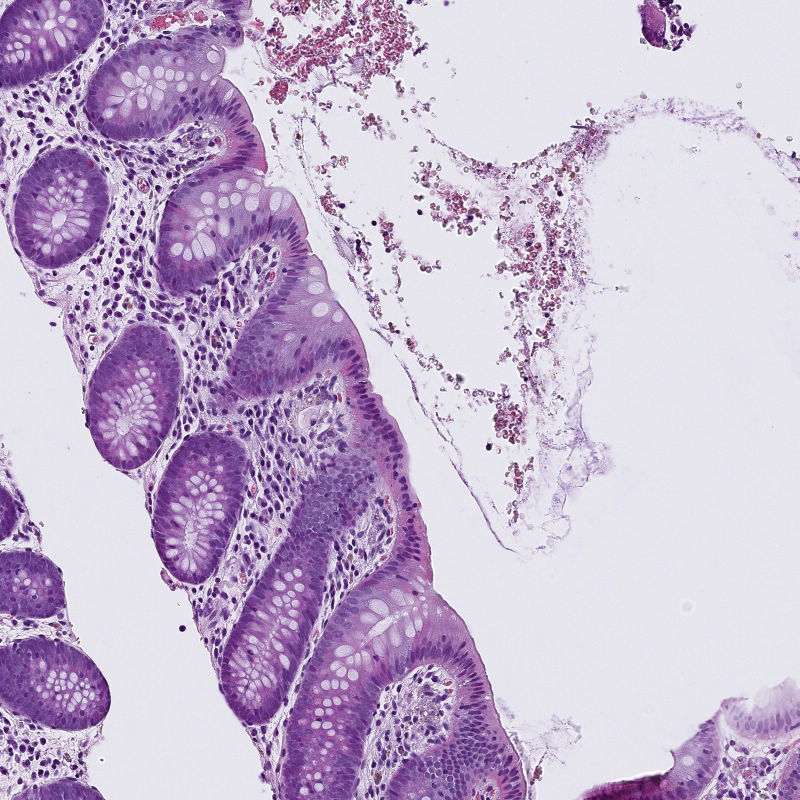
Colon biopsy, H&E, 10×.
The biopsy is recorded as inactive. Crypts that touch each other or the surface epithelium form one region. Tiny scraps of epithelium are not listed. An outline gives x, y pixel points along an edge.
Epithelium makes up about 50% of the tissue, in 12 regions, 9 cut by the border.
Epithelium:
(0, 87) (27, 85) (83, 54) (103, 25) (100, 0) (13, 2) (0, 18)
(213, 0) (223, 19) (142, 40) (103, 64) (88, 84) (84, 111) (101, 134) (123, 142) (157, 138) (186, 123) (208, 123) (224, 135) (225, 152) (165, 204) (157, 277) (181, 296) (253, 245) (275, 245) (277, 281) (244, 327) (227, 375) (211, 395) (229, 411) (334, 373) (351, 423) (338, 452) (301, 489) (288, 534) (244, 604) (220, 664) (223, 694) (248, 724) (275, 716) (318, 618) (332, 545) (384, 485) (397, 512) (395, 541) (338, 606) (307, 665) (285, 734) (283, 799) (352, 799) (382, 694) (421, 667) (440, 667) (454, 680) (450, 733) (405, 760) (383, 799) (472, 799) (484, 785) (493, 799) (527, 799) (520, 753) (502, 726) (474, 640) (433, 587) (410, 457) (369, 379) (363, 340) (313, 252) (297, 199) (265, 183) (269, 166) (253, 114) (222, 75) (227, 51) (244, 43) (252, 0)
(646, 1) (639, 9) (642, 33) (653, 46) (658, 48) (664, 47) (668, 43) (666, 40) (666, 16) (656, 5)
(76, 148) (57, 148) (37, 159) (15, 200) (17, 242) (27, 258) (49, 270) (74, 263) (99, 242) (110, 203) (99, 167)
(150, 324) (123, 333) (92, 376) (86, 425) (96, 447) (125, 471) (141, 466) (161, 447) (180, 400) (184, 371) (178, 348)
(0, 486) (0, 542) (7, 538) (14, 530) (18, 521) (18, 510) (10, 493)
(219, 433) (206, 433) (182, 445) (162, 476) (155, 500) (153, 538) (158, 555) (175, 578) (192, 585) (202, 584) (218, 570) (245, 498) (246, 452)
(0, 649) (0, 699) (9, 708) (70, 732) (93, 727) (107, 716) (112, 702) (109, 685) (96, 664) (78, 649) (45, 637)
(0, 553) (0, 613) (32, 619) (54, 616) (66, 601) (65, 585) (57, 567) (46, 557) (31, 551)
(799, 690) (789, 687) (750, 712) (742, 698) (724, 699) (719, 710) (678, 749) (670, 750) (674, 761) (668, 771) (600, 786) (582, 799) (695, 799) (710, 784) (720, 765) (720, 717) (725, 716) (734, 732) (752, 742) (765, 743) (791, 736) (799, 731)
(799, 743) (780, 774) (779, 799) (799, 799)
(104, 799) (97, 790) (72, 779) (36, 786) (14, 799)